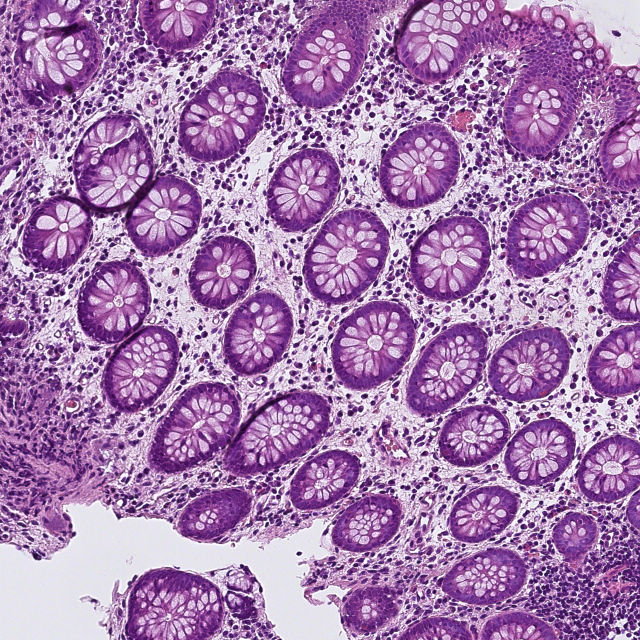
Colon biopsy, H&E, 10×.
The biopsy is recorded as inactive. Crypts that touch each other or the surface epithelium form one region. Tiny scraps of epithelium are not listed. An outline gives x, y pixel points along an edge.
Epithelium:
93,0 35,0 15,17 16,85 28,105 40,108 81,90 97,71 103,45 84,16
133,116 109,113 94,122 74,153 77,195 52,197 32,213 22,250 36,267 55,273 75,264 91,241 95,218 123,215 134,245 155,258 196,234 203,211 199,193 159,170
141,0 140,16 148,35 158,46 173,52 196,47 216,21 216,0
245,73 220,71 185,105 178,124 179,143 193,159 214,162 229,157 259,132 266,100 261,87
404,0 324,0 287,57 282,81 289,96 317,110 341,101 359,76 377,20
442,125 425,122 412,127 383,155 379,182 389,202 407,210 439,201 455,184 462,157 458,142
408,0 394,44 413,75 438,83 475,54 517,51 523,66 503,119 513,146 531,157 548,153 585,101 600,101 611,120 600,146 602,176 619,190 639,187 639,66 613,63 586,23 555,6 511,11 501,0
238,237 221,235 198,253 189,272 191,295 206,308 229,307 253,284 258,269 256,258
324,150 306,148 288,157 269,183 268,213 289,232 318,223 337,198 341,174 335,159
370,211 339,212 323,225 305,253 306,285 315,298 327,305 355,300 386,265 390,235 380,218
473,217 440,219 410,249 412,281 427,297 440,302 460,299 475,290 491,261 490,236
581,200 566,193 540,194 517,212 507,233 506,256 518,277 547,275 579,252 591,226
639,231 619,249 607,268 601,291 607,311 629,324 613,330 595,348 588,363 592,386 610,398 639,390
0,322 0,333 10,337 21,336 28,328 24,320 4,318
113,261 81,290 77,316 89,337 119,344 105,367 102,389 118,412 132,414 151,406 171,384 180,345 166,328 146,324 152,294 144,274 126,261
148,461 156,471 174,475 221,454 225,466 238,476 263,474 315,447 330,426 331,409 316,393 297,390 269,399 241,424 241,405 234,392 219,382 202,382 188,389 163,419
272,292 250,297 234,312 224,331 223,353 237,374 254,376 269,371 290,344 295,326 290,307
401,305 374,301 342,321 331,345 331,359 337,376 349,389 363,392 392,378 409,360 417,331 410,313
406,401 417,414 440,414 474,390 487,371 499,396 520,404 547,396 563,382 573,352 557,330 533,327 508,340 487,368 489,343 484,332 473,323 459,323 426,347 407,383
251,498 239,488 211,492 185,509 178,521 180,531 195,541 221,537 249,516
358,459 346,450 331,450 308,461 290,484 294,505 304,511 317,511 342,499 358,482 362,470
398,501 383,494 369,495 357,501 334,521 332,541 339,548 356,554 381,548 397,533 403,511
438,439 444,459 460,468 487,463 505,450 507,472 528,488 545,485 562,475 571,465 577,446 574,432 560,419 536,420 512,435 508,419 485,405 456,412 445,423
517,497 500,486 483,486 472,490 448,514 451,533 457,540 473,545 501,534 513,522 518,511
615,434 588,451 579,465 576,478 581,491 591,501 611,503 630,496 626,515 639,530 639,443
125,633 129,639 211,639 228,614 244,621 256,618 254,578 232,568 222,590 198,574 151,570 131,591
389,586 367,586 353,594 344,608 344,618 353,630 362,634 374,632 397,615 398,596
462,622 436,616 412,626 398,639 472,639
527,566 511,550 489,548 453,566 442,582 443,590 454,600 488,606 515,595 524,586
482,633 482,639 558,639 545,622 522,611 492,618
578,512 567,514 555,526 553,542 557,549 573,562 580,560 597,541 596,524 589,516
Epithelium makes up about 50% of the tissue, in 31 regions, 10 cut by the border.